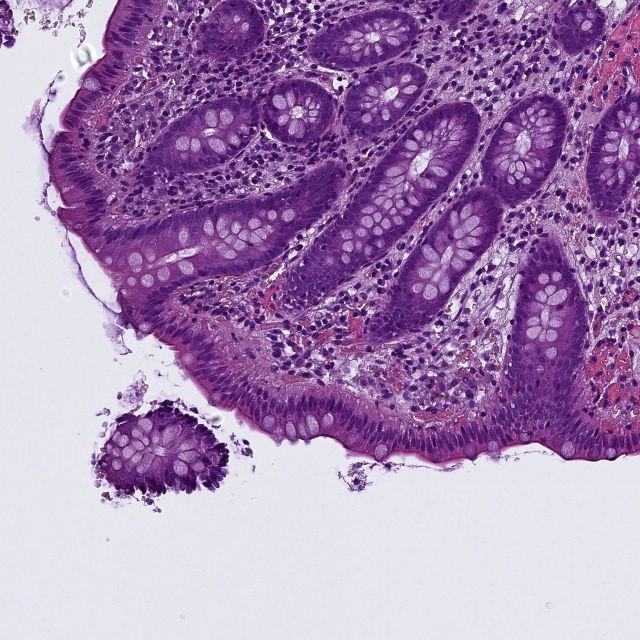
Colonic mucosa, H&E; the field is about 0.6 mm wide.
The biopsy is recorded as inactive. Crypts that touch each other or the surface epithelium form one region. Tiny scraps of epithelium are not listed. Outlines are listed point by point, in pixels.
Epithelium:
(118, 1) (102, 56) (81, 77) (46, 152) (62, 201) (58, 217) (110, 277) (120, 322) (168, 346) (210, 404) (274, 440) (329, 438) (377, 462) (414, 457) (441, 466) (530, 444) (568, 461) (639, 454) (639, 416) (606, 419) (587, 411) (588, 306) (554, 239) (539, 242) (519, 267) (500, 381) (473, 415) (444, 424) (414, 421) (335, 387) (272, 384) (256, 367) (250, 347) (225, 327) (193, 321) (177, 304) (186, 286) (238, 278) (270, 264) (332, 208) (347, 172) (329, 162) (270, 194) (138, 224) (117, 217) (112, 187) (94, 167) (100, 108) (145, 48) (165, 0)
(332, 97) (314, 82) (295, 79) (275, 86) (262, 104) (243, 95) (214, 99) (173, 123) (156, 140) (145, 162) (135, 170) (133, 181) (147, 187) (162, 172) (193, 174) (223, 165) (250, 144) (262, 122) (287, 144) (301, 146) (315, 141) (334, 119)
(251, 3) (229, 0) (207, 18) (200, 28) (199, 50) (203, 56) (226, 62) (241, 58) (258, 46) (265, 25)
(470, 104) (443, 105) (406, 132) (344, 214) (286, 274) (284, 303) (296, 309) (315, 306) (383, 257) (461, 173) (477, 144) (481, 123)
(419, 27) (414, 18) (403, 11) (372, 10) (325, 30) (312, 41) (309, 53) (313, 60) (331, 69) (368, 67) (408, 49) (415, 42)
(424, 71) (411, 63) (398, 63) (354, 85) (344, 100) (344, 124) (349, 133) (373, 138) (391, 128) (422, 95) (428, 78)
(557, 98) (533, 94) (500, 121) (481, 163) (487, 188) (464, 195) (415, 248) (373, 316) (368, 342) (383, 345) (429, 324) (494, 243) (503, 205) (526, 201) (543, 186) (569, 128)
(438, 17) (447, 23) (456, 22) (473, 11) (480, 0) (440, 0)
(592, 0) (579, 2) (566, 9) (556, 23) (556, 37) (560, 46) (571, 55) (592, 47) (605, 32) (606, 13)
(637, 93) (617, 101) (606, 112) (594, 132) (585, 179) (591, 206) (604, 223) (612, 222) (618, 217) (623, 202) (639, 176)
(98, 463) (107, 480) (127, 493) (200, 487) (210, 491) (226, 476) (230, 454) (195, 417) (164, 403) (147, 413) (125, 414)
Epithelium makes up about 50% of the tissue, in 11 regions, 5 cut by the border.